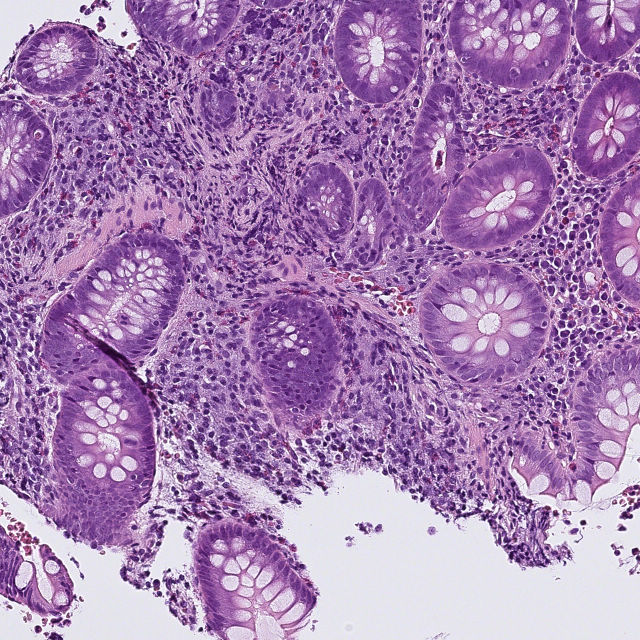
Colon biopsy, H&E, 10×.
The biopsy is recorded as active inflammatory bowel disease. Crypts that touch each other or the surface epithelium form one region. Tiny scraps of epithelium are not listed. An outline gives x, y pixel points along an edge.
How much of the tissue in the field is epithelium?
About 40%.
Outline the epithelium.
14,100 0,101 0,219 22,209 36,194 54,152 45,123
81,27 60,24 35,35 20,54 16,67 19,81 40,95 63,95 83,84 97,63 98,52
125,0 139,28 194,57 222,39 240,9 239,0
214,77 203,85 199,111 211,128 225,133 237,119 238,104 228,82 221,77
551,166 534,149 513,146 483,161 456,187 466,165 466,109 458,90 437,84 423,104 392,201 377,179 365,181 355,195 341,169 318,164 296,203 318,232 334,243 347,243 352,257 370,266 382,258 397,225 418,233 439,213 442,232 460,248 487,249 517,239 538,223 551,202 556,180
347,0 335,32 337,68 361,99 390,102 408,87 420,60 420,2
456,1 449,38 468,72 496,85 522,89 547,79 560,66 571,30 564,0
627,73 601,82 576,124 572,155 584,173 598,179 621,168 639,150 639,81
578,0 576,35 580,47 591,58 599,62 610,61 628,52 639,40 639,0
158,234 131,233 112,244 44,326 43,356 67,386 52,442 57,522 96,547 130,542 157,471 140,370 186,283 179,249
639,175 613,196 600,230 600,253 611,282 639,306
282,295 269,300 255,314 250,341 270,408 286,421 297,421 329,406 338,376 340,340 322,306 303,297
468,263 435,277 418,307 420,328 447,371 489,386 524,373 535,361 550,309 536,283 517,268
639,348 627,346 606,352 580,384 572,406 576,458 567,468 528,431 513,431 500,443 499,450 526,482 544,477 544,495 570,500 576,498 579,483 593,493 608,482 599,474 599,467 620,466 631,430 639,424 639,418 631,413 618,412 610,394 617,393 620,401 627,402 626,387 633,386 639,395
0,525 0,595 46,617 65,613 75,596 66,566 50,547 40,549 42,570 51,588 47,598 39,587 36,565 24,558
208,529 193,553 208,628 227,639 230,629 252,630 258,611 280,621 300,607 300,615 282,626 296,631 318,600 260,530 230,521